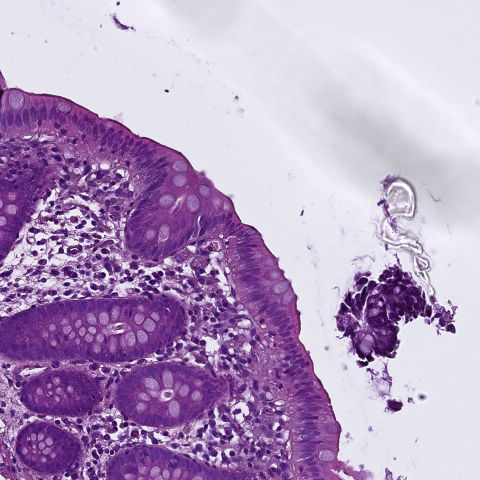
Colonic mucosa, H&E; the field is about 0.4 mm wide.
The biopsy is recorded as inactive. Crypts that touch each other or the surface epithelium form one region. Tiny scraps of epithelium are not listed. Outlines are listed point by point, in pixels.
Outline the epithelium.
0,68 0,138 54,134 129,175 136,189 125,227 131,252 160,261 187,244 219,244 241,306 275,347 272,373 286,403 298,479 344,479 342,430 300,339 297,296 261,234 182,154 67,98 11,87
39,160 18,177 0,176 0,269 51,183
188,318 184,306 170,295 55,301 5,318 0,323 0,356 15,363 117,365 166,347 181,335
104,392 94,377 74,368 46,370 22,384 20,398 34,413 80,418 93,412
115,405 141,425 171,429 202,417 228,386 222,377 200,367 155,363 136,368 120,382
396,266 378,281 360,279 356,291 338,305 336,327 363,359 393,357 400,345 399,321 432,312 424,290
17,436 15,453 24,466 37,474 60,474 81,462 83,449 79,441 49,422 32,422
107,466 107,479 259,479 241,465 212,467 184,454 151,445 127,449
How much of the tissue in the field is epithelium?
About 50%.